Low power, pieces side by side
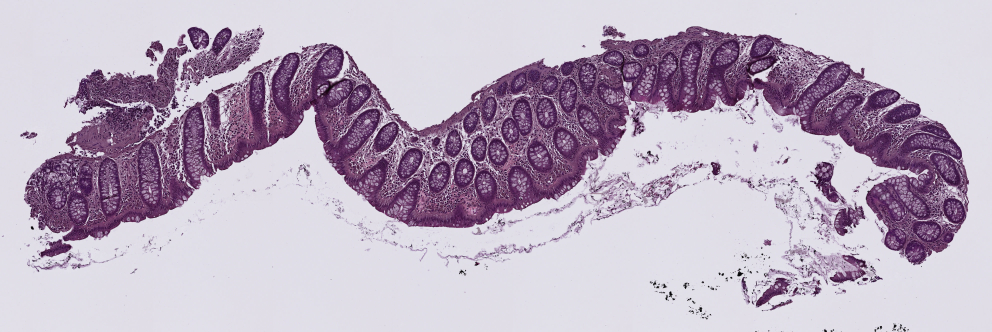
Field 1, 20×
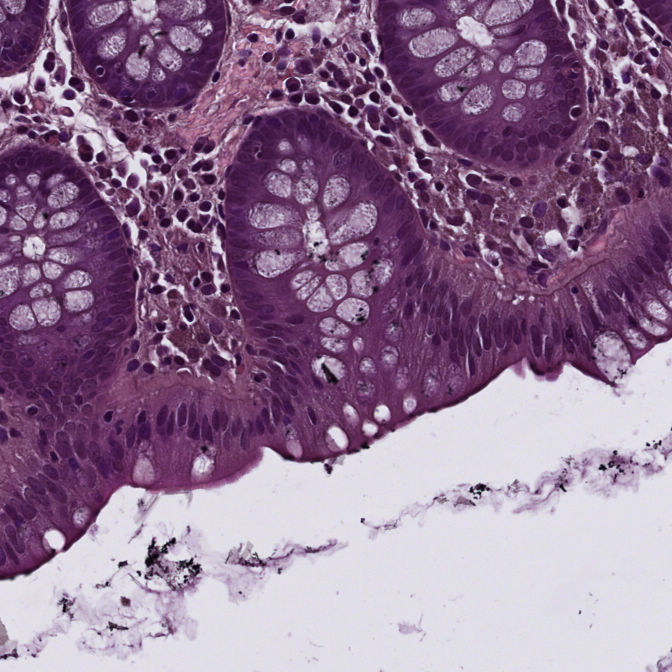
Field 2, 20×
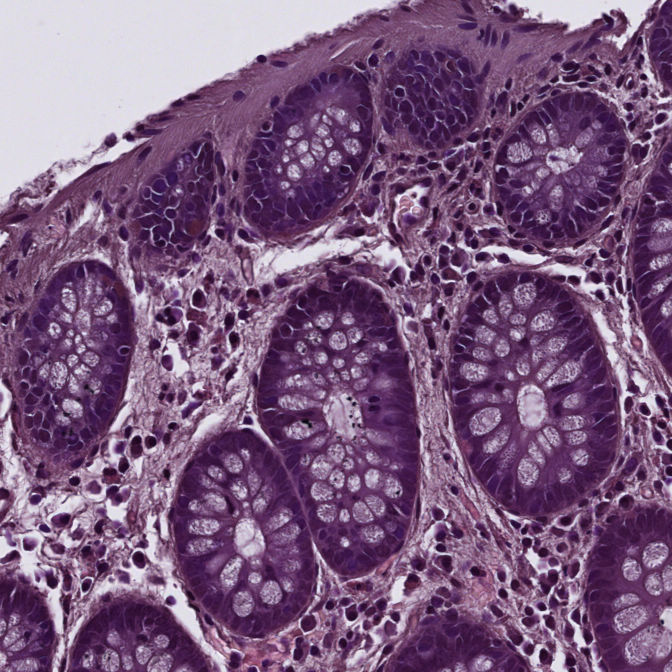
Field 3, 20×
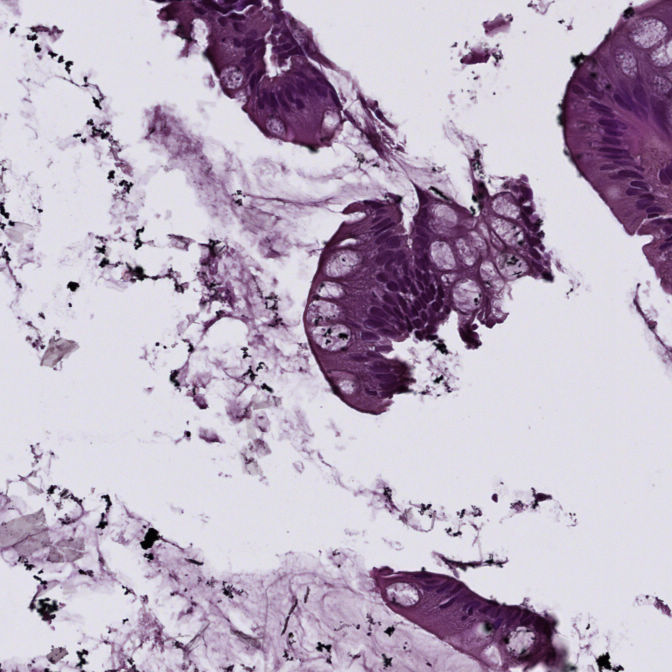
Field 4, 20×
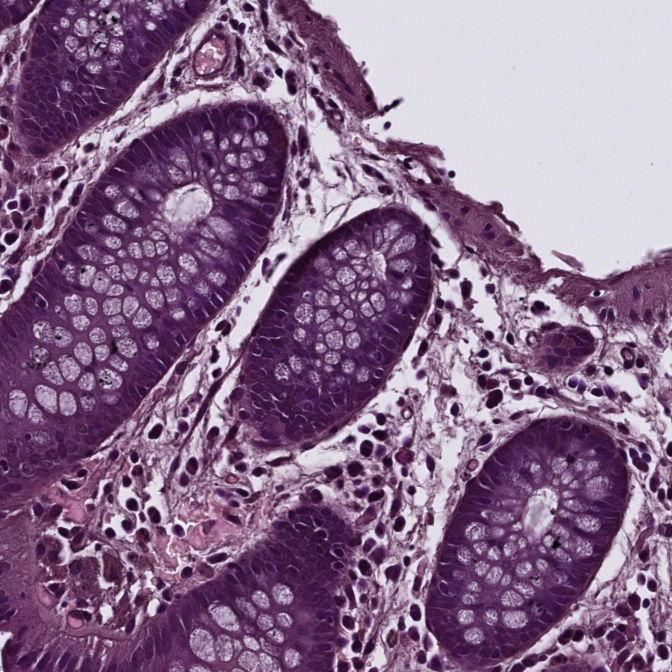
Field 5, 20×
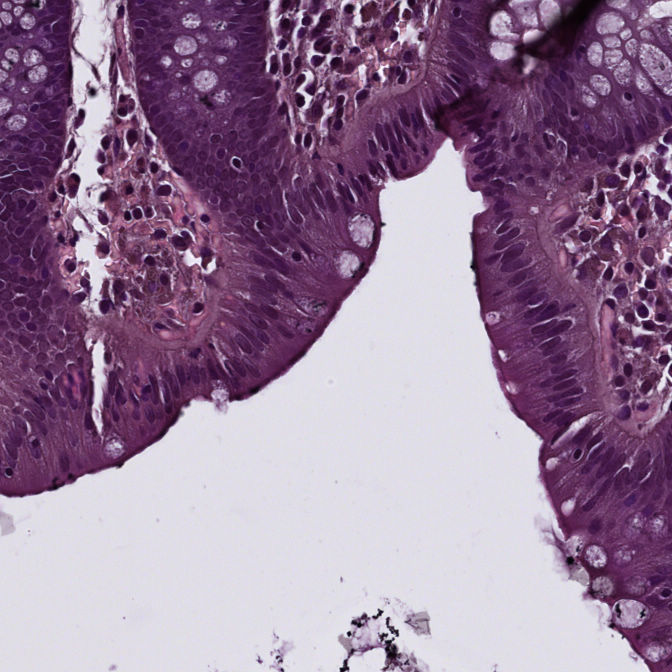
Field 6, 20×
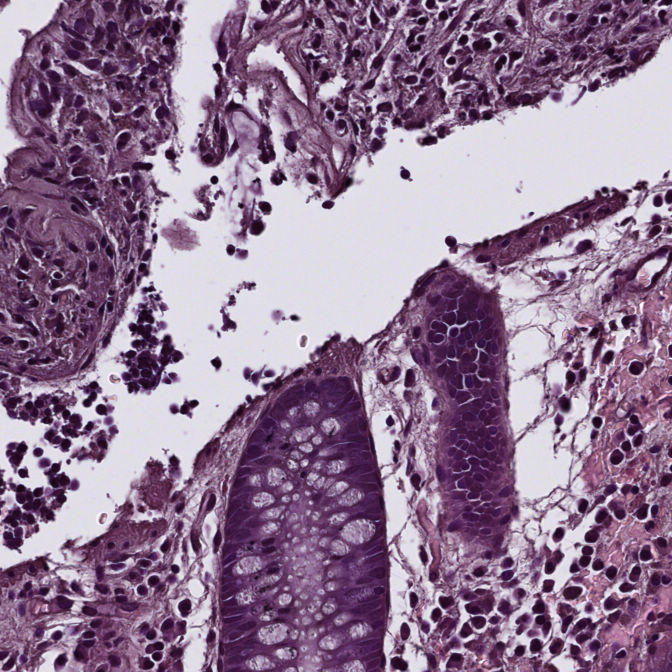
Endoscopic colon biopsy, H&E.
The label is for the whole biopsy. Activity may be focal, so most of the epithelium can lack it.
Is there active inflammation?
Colonic mucosa without active inflammation.